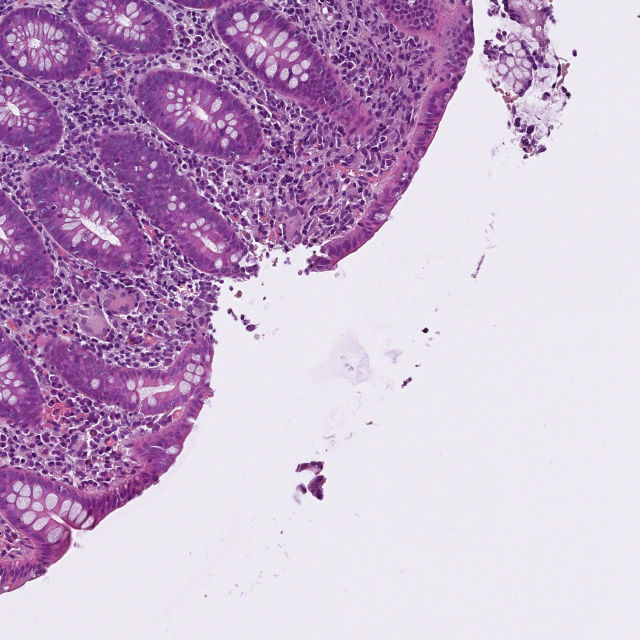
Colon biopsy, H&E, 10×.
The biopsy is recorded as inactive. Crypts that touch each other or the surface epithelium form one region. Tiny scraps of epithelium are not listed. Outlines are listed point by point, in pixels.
Epithelium makes up about 45% of the tissue, in 12 regions, 9 cut by the border.
Epithelium:
0,76 0,140 36,154 53,149 63,132 55,108 26,82
0,23 0,54 23,75 59,82 76,78 87,68 91,46 75,27 45,9 24,7 14,10
73,7 89,35 128,54 160,53 174,36 167,16 143,0 78,0
140,83 139,106 174,140 201,154 230,161 254,158 260,152 263,134 255,116 240,99 217,84 173,69 153,71
171,0 195,9 224,4 216,17 217,32 266,85 357,129 367,123 361,103 296,26 260,0
473,0 455,0 450,5 440,0 371,0 399,28 431,40 438,58 437,80 427,94 416,129 389,179 355,228 325,245 313,258 316,271 332,270 370,240 388,221 412,182 473,54
549,0 502,0 509,17 529,30 538,46 533,49 525,40 515,37 493,53 498,76 518,96 524,95 531,87 544,58 542,51 548,42 546,24 553,11
0,190 0,273 25,285 47,286 54,274 49,255 26,217
29,177 40,218 64,249 109,271 131,272 144,266 149,252 146,239 119,203 67,169 43,168
101,141 103,165 131,192 146,215 176,240 193,265 221,280 235,282 257,274 255,253 153,141 133,133 115,133
208,342 190,345 166,368 119,367 72,343 47,344 46,358 79,392 147,416 178,412 169,427 133,444 138,462 133,475 101,492 87,493 29,471 0,467 0,511 29,540 22,545 21,558 0,559 0,594 42,576 68,551 73,530 92,530 175,463 212,390 214,349
0,326 0,417 32,428 42,420 43,398 21,350